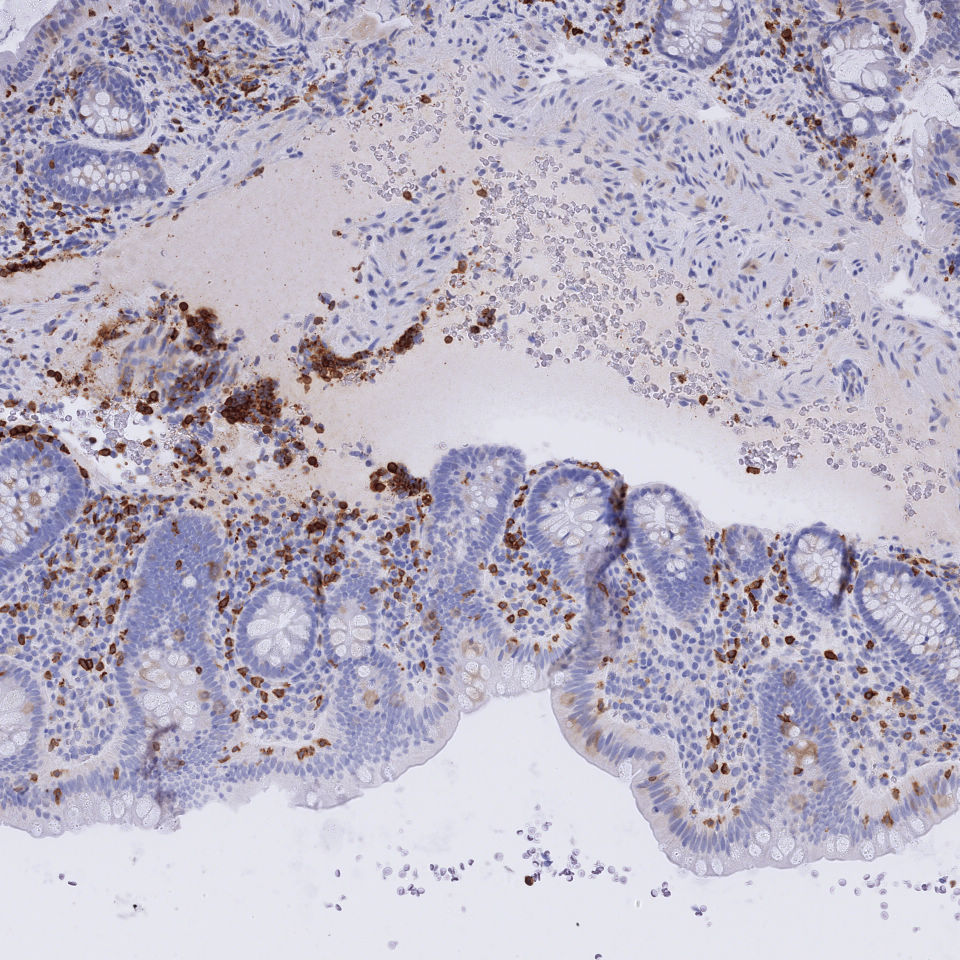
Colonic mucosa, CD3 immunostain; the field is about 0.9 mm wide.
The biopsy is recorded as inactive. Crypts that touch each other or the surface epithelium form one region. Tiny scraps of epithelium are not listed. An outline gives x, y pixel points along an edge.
Epithelium makes up about 30% of the tissue, in 11 regions, 7 cut by the border.
Epithelium:
127,0 59,0 32,26 14,51 0,52 0,100 35,81 67,37
73,77 71,100 81,127 93,138 131,142 147,131 151,124 148,109 129,77 100,63 84,67
149,0 163,21 180,34 232,16 252,21 282,42 309,45 349,29 364,13 345,2 319,14 295,0
659,0 653,41 658,53 673,64 701,73 720,65 735,47 742,29 740,0
818,0 847,17 816,36 821,91 858,141 864,182 896,221 910,208 882,140 929,81 951,104 948,119 935,117 923,139 911,139 925,238 959,248 959,0
37,162 46,186 78,205 154,200 166,189 161,166 136,152 69,143 50,148
959,764 916,777 878,810 860,792 818,691 795,667 774,660 757,687 763,779 728,817 697,820 671,750 651,748 624,726 603,720 600,675 613,653 606,635 610,572 631,546 656,598 678,623 688,623 707,604 714,575 700,514 667,483 620,497 592,469 563,467 544,476 528,499 526,535 580,604 579,616 545,643 521,640 485,601 487,562 527,472 522,450 497,443 453,447 430,472 424,540 438,579 425,615 434,682 423,698 407,691 403,666 381,644 383,594 376,577 355,573 325,604 321,641 337,685 322,736 296,752 268,748 245,755 241,712 210,637 229,552 219,525 196,512 164,522 146,546 112,664 126,719 103,758 75,770 59,766 44,749 48,699 41,681 20,664 0,661 0,826 33,838 97,823 142,827 144,802 157,814 153,829 160,830 210,801 249,803 271,783 292,792 296,807 344,806 362,789 393,782 434,757 462,713 470,715 492,698 547,689 568,745 613,777 628,776 635,806 666,858 705,878 797,868 822,858 871,862 897,854 959,810
44,433 23,432 0,452 0,581 72,522 90,481 64,445
299,581 276,581 264,587 246,604 238,620 235,639 240,660 266,680 292,678 310,661 316,647 316,606
735,524 724,534 726,556 743,575 759,577 771,562 770,547 758,530 749,525
799,532 787,552 787,569 807,607 835,614 852,590 867,629 959,724 959,612 950,595 896,559 875,560 857,573 855,549 821,524